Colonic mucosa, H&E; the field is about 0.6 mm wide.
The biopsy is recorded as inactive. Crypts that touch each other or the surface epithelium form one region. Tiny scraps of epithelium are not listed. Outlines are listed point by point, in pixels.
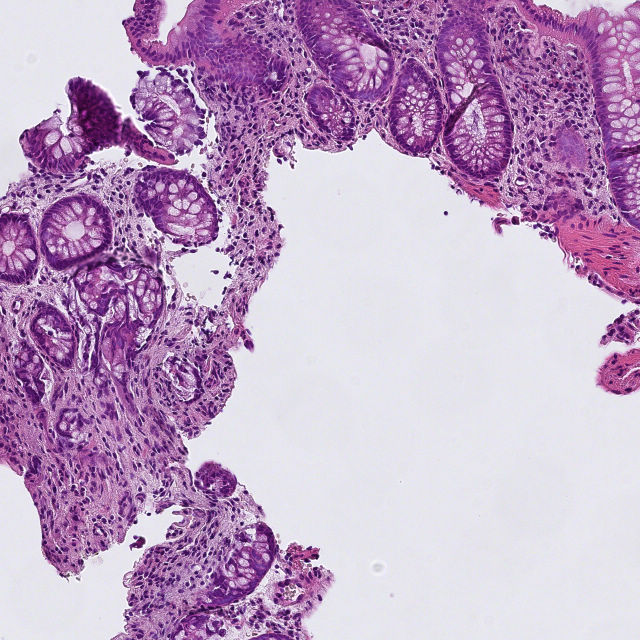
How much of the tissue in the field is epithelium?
About 40%.
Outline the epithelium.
206,114 190,88 173,75 161,72 143,79 130,98 147,122 143,133 128,118 122,122 108,97 78,76 68,81 66,89 70,101 66,121 69,132 64,135 57,108 51,117 25,129 19,140 27,157 57,174 71,173 85,165 94,152 121,145 126,147 127,155 134,149 150,160 171,165 177,162 177,156 202,144
124,22 133,50 149,65 203,64 233,86 266,98 289,83 285,60 227,27 235,11 255,0 195,0 165,41 159,39 164,0 134,0 133,13
295,0 297,28 333,84 318,84 306,97 309,115 321,131 339,143 350,141 358,119 346,97 377,100 396,78 388,105 394,142 419,155 442,140 451,161 479,182 505,171 515,132 494,67 485,9 513,4 541,35 580,47 588,61 613,200 639,231 639,1 621,14 593,8 570,16 534,0 453,0 456,8 435,41 442,96 415,62 395,75 393,51 352,0
561,126 553,136 555,154 558,160 569,167 582,165 588,155 584,142 575,128
86,193 54,203 37,232 24,215 0,217 1,281 27,283 42,259 59,272 71,272 60,290 66,311 42,304 30,322 34,343 23,342 13,361 34,403 44,397 52,371 75,364 127,400 143,336 167,306 160,272 140,260 121,263 105,256 114,235 110,213
138,177 135,200 158,230 189,247 205,246 218,238 219,211 196,177 169,168 149,170
68,407 59,413 54,427 62,437 76,440 84,433 87,422 82,414 75,409
195,475 193,480 195,486 219,500 230,496 236,488 236,482 231,473 213,462 206,463
267,525 252,524 237,536 233,553 197,596 194,607 175,625 170,639 224,639 221,608 253,593 278,554 274,534